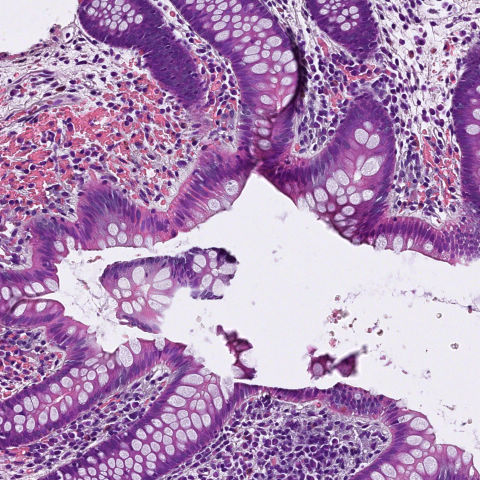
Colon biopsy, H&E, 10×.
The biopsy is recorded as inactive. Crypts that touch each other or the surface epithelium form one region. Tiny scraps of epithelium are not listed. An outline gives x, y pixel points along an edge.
Epithelium makes up about 50% of the tissue, in 6 regions, 4 cut by the border.
Epithelium:
479,47 465,59 451,108 461,150 463,213 436,226 416,217 390,215 397,141 388,113 371,98 353,104 320,153 292,156 308,67 303,50 263,2 169,0 231,64 241,97 236,145 204,149 165,210 144,207 97,182 81,194 72,219 41,215 29,223 29,266 0,270 0,321 42,329 62,352 63,363 43,381 0,400 0,451 40,439 153,369 167,369 169,384 137,422 39,479 158,479 204,449 235,408 261,390 251,382 254,369 243,360 235,363 238,379 225,381 206,372 185,345 167,338 139,338 136,350 127,342 127,364 118,348 106,351 88,326 65,313 60,301 44,297 59,289 57,265 71,249 148,249 226,210 252,173 292,201 304,203 354,245 411,251 453,265 477,260
80,0 78,18 89,35 137,53 154,79 196,121 202,119 205,91 196,60 148,0
304,0 318,26 354,56 364,61 376,51 379,28 367,0
237,260 221,247 194,246 176,256 119,261 103,271 99,282 116,303 119,319 155,335 159,333 158,318 169,307 156,296 170,299 179,288 188,287 196,300 219,300 216,285 230,284
272,390 285,400 320,402 345,416 380,421 389,430 388,448 348,479 479,479 474,462 463,449 437,443 428,418 397,399 341,381 327,388
308,368 310,377 313,380 317,380 325,375 331,375 335,370 342,377 346,378 351,375 355,361 351,356 337,360 331,355 322,355 314,358